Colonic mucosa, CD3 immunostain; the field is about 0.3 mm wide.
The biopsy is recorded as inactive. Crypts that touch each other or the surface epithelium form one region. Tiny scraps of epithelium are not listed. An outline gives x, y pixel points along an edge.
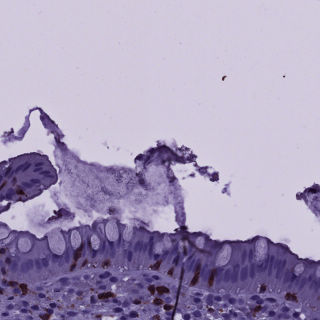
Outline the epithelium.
0,163 3,276 38,283 91,261 132,272 148,269 206,291 270,292 319,317 319,258 301,257 264,236 219,240 201,231 162,232 115,217 56,226 41,235 16,229 3,215 13,204 39,196 56,173 38,152
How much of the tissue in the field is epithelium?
About 40%.